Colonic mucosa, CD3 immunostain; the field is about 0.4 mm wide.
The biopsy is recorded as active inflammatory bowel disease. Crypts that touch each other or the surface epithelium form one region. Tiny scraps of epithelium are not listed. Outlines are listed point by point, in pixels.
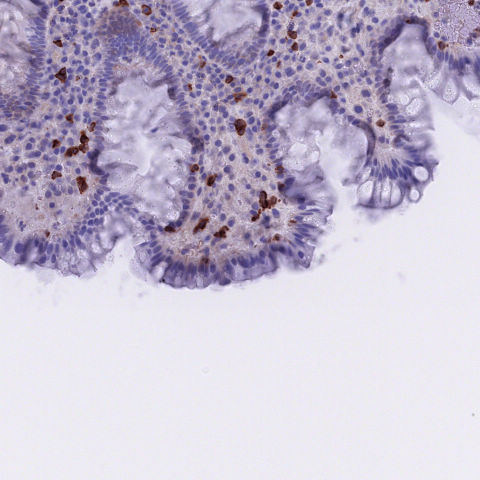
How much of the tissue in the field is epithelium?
About 50%.
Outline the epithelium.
0,259 30,271 41,268 81,276 95,272 120,241 131,237 134,258 144,273 176,289 243,284 275,274 281,265 307,269 313,246 324,233 315,223 327,222 336,199 317,163 301,171 285,163 292,144 289,135 307,140 314,130 338,130 334,144 349,145 356,152 344,183 357,187 357,202 373,220 378,212 415,203 434,179 439,161 431,154 426,94 416,81 403,86 401,80 418,75 425,82 441,72 433,90 451,104 460,93 474,99 465,81 479,88 479,48 447,47 433,37 426,20 412,13 396,17 372,43 371,90 393,137 391,152 377,148 372,127 330,90 308,80 288,85 261,122 265,156 280,193 293,208 287,230 260,247 195,258 175,251 166,239 185,225 195,206 205,142 165,52 133,15 111,13 97,30 103,61 96,72 89,190 68,223 54,231 21,231 0,208; excluding 123,83 127,84 123,93 129,96 134,96 140,92 149,93 164,85 168,86 167,90 162,95 161,101 149,111 146,120 140,120 137,112 132,114 131,124 129,126 131,129 135,129 137,127 148,129 149,133 147,136 150,139 155,139 159,143 159,148 162,151 167,149 172,150 177,141 180,139 184,139 191,145 191,152 184,158 176,157 174,160 177,169 166,176 161,182 156,180 156,177 163,169 161,165 157,165 155,167 155,172 149,173 146,176 150,181 148,188 164,195 161,202 146,200 134,187 126,191 113,189 111,187 113,184 119,183 123,176 126,177 137,169 134,165 116,160 114,161 111,156 107,155 107,152 112,149 122,151 128,155 131,155 134,152 133,145 135,139 132,135 129,134 120,142 115,144 104,136 107,133 116,133 120,135 125,130 123,117 112,114 114,110 121,111 126,106 124,102 121,102 117,98 121,91 120,85
47,0 0,0 0,115 9,120 31,116 43,99
162,0 194,44 229,69 252,64 267,44 267,0